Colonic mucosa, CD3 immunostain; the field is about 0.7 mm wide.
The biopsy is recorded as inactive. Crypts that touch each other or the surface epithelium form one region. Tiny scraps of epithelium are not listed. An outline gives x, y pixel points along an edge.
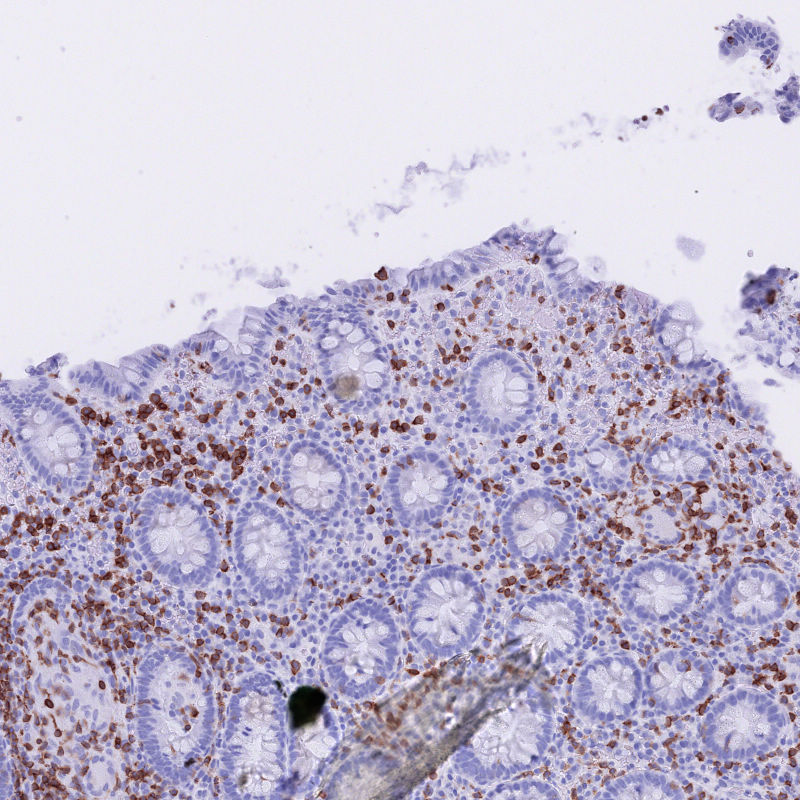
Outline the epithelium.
799,76 792,71 788,79 771,92 772,103 769,105 757,100 757,93 740,98 739,91 728,92 717,98 707,108 707,114 717,122 724,122 733,117 746,118 762,114 765,109 777,114 783,124 789,124 799,116
727,27 718,44 722,57 735,60 754,50 759,52 759,58 767,66 771,66 778,58 781,39 771,25 756,21 736,21
603,285 583,276 573,258 559,257 564,253 564,241 553,229 525,232 516,227 503,228 476,246 456,251 433,265 413,270 382,269 373,278 343,283 318,297 298,298 288,294 267,307 249,307 236,342 210,327 172,347 162,343 124,357 118,365 91,361 69,370 67,379 81,393 134,404 172,363 196,357 235,393 254,394 263,385 264,362 270,345 278,336 298,329 314,338 322,378 331,395 355,413 367,414 381,406 387,397 393,370 371,317 377,305 454,289 505,258 540,263 558,297 570,304 593,302 600,296
55,355 30,368 25,379 0,376 0,412 15,428 22,456 39,482 76,494 86,487 92,454 87,432 64,403 57,383 66,359
499,351 472,368 461,392 477,427 489,438 505,442 534,419 538,391 529,370
665,307 654,323 654,332 667,360 675,369 694,373 719,371 718,360 706,353 699,353 696,349 692,334 700,328 698,317 695,314 684,317 676,303
791,270 788,267 781,269 773,265 764,274 749,274 741,290 744,297 741,306 759,315 764,310 775,310 781,302 783,286
149,493 137,514 140,552 152,569 171,584 186,588 205,585 220,560 220,543 205,511 186,491 157,489
249,502 236,520 237,564 256,593 267,600 281,600 292,595 301,580 301,542 295,527 278,510 262,502
294,445 283,459 281,487 298,512 313,521 328,522 344,507 348,496 345,470 329,450 314,442
435,452 418,449 403,455 387,476 391,504 407,527 432,524 443,516 452,500 455,473 450,462
532,488 512,500 502,517 502,529 511,554 522,563 549,565 567,553 576,535 576,518 556,494
608,436 585,453 585,463 594,485 612,496 626,485 630,477 630,463 620,445
647,448 644,465 656,482 702,495 709,491 719,468 711,452 697,440 667,435
60,580 54,577 42,577 31,580 23,588 17,597 12,614 12,629 17,634 24,633 28,615 34,605 41,599 49,600 52,611 60,617 67,615 69,592
369,601 358,601 333,621 321,654 333,685 354,700 371,697 382,687 401,645 392,614
454,566 425,574 408,603 409,631 420,648 434,659 467,649 485,619 485,591 469,572
576,598 545,593 521,604 505,628 506,659 532,673 568,660 579,647 587,625 585,607
640,564 628,573 622,586 621,600 631,614 641,621 666,623 691,608 697,584 686,569 664,561
737,572 718,595 722,613 736,625 760,627 780,618 789,601 789,592 778,575 759,569
0,728 0,799 9,799 9,767 5,741
169,645 156,650 140,666 135,729 157,774 174,784 188,784 216,735 214,689 185,648
235,690 220,757 226,799 291,799 317,787 318,799 410,794 411,777 400,760 383,751 351,757 331,771 340,755 340,731 319,689 302,687 287,702 281,684 258,673
548,693 520,680 495,688 465,715 452,750 454,766 480,783 535,767 554,732 554,704
714,672 699,655 685,649 661,655 644,672 626,656 598,658 579,676 576,705 593,722 615,724 627,719 646,693 653,707 678,713 707,696
770,697 741,690 719,702 700,724 707,751 723,761 763,758 785,727 785,715
558,795 558,793 547,783 542,782 540,780 528,780 518,782 513,785 508,785 504,788 500,788 493,792 488,799 561,799
597,797 597,799 684,799 677,785 664,775 651,771 635,771 623,775 611,782
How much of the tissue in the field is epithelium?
About 35%.